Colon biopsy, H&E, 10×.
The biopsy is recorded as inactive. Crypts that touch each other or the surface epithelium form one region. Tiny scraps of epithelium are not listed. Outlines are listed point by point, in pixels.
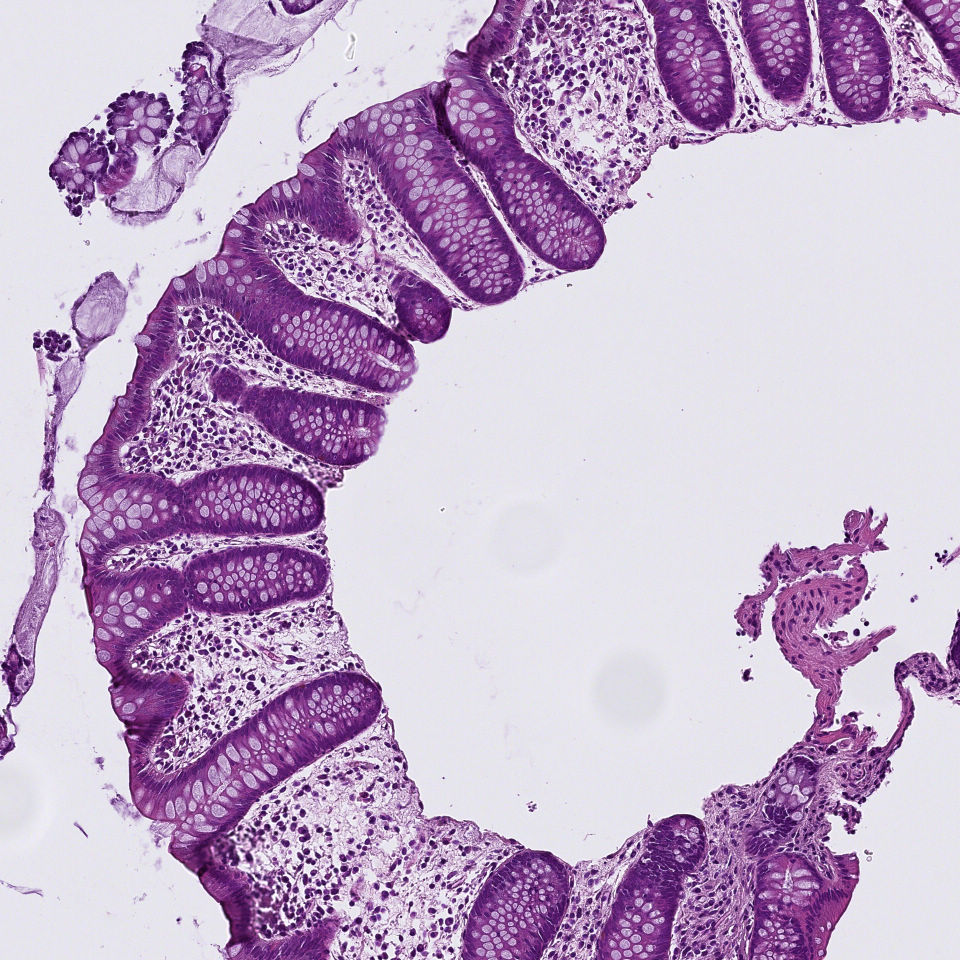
Epithelium:
(167, 98) (145, 91) (121, 95) (107, 118) (111, 142) (105, 145) (85, 131) (73, 133) (50, 166) (51, 177) (88, 201) (125, 188) (137, 169) (138, 151) (159, 144) (171, 128) (174, 111)
(534, 0) (496, 0) (466, 49) (447, 59) (441, 81) (346, 119) (304, 156) (293, 177) (234, 216) (213, 258) (171, 280) (137, 336) (132, 377) (79, 476) (77, 494) (89, 511) (78, 542) (97, 660) (110, 675) (111, 704) (125, 728) (130, 796) (144, 817) (159, 824) (159, 834) (169, 837) (172, 856) (221, 907) (229, 924) (226, 959) (330, 958) (338, 927) (332, 918) (283, 940) (262, 939) (249, 887) (214, 857) (213, 847) (265, 794) (367, 730) (383, 698) (360, 673) (308, 680) (273, 699) (188, 767) (159, 771) (152, 749) (190, 692) (175, 673) (144, 672) (135, 665) (134, 650) (189, 610) (247, 615) (312, 600) (330, 574) (317, 555) (278, 544) (209, 553) (183, 569) (119, 571) (113, 558) (127, 547) (173, 535) (306, 533) (325, 518) (325, 499) (302, 475) (269, 465) (229, 465) (181, 482) (130, 473) (122, 448) (144, 423) (153, 387) (179, 355) (181, 316) (193, 305) (221, 308) (271, 353) (301, 369) (387, 395) (411, 384) (417, 360) (404, 337) (354, 307) (307, 295) (265, 252) (265, 232) (277, 222) (305, 223) (345, 245) (361, 238) (362, 225) (344, 190) (350, 162) (373, 171) (440, 269) (479, 304) (515, 297) (525, 269) (479, 186) (456, 164) (454, 148) (484, 174) (509, 225) (537, 257) (568, 272) (598, 262) (607, 242) (603, 226) (548, 164) (521, 145) (514, 113) (490, 77)
(197, 42) (190, 45) (183, 55) (186, 90) (178, 116) (177, 141) (205, 150) (216, 140) (227, 122) (231, 104) (224, 68) (216, 63) (214, 54) (206, 45)
(277, 0) (286, 12) (293, 15) (306, 13) (325, 0)
(642, 0) (653, 19) (656, 65) (669, 98) (696, 127) (722, 127) (735, 114) (736, 85) (707, 0)
(740, 0) (742, 35) (766, 91) (786, 106) (798, 102) (814, 57) (805, 0)
(818, 0) (819, 38) (831, 97) (845, 116) (873, 122) (888, 107) (893, 60) (883, 29) (866, 0)
(903, 0) (959, 81) (959, 0)
(210, 381) (217, 397) (251, 414) (272, 436) (338, 467) (357, 465) (373, 456) (388, 419) (383, 407) (367, 401) (250, 385) (230, 369)
(401, 271) (391, 283) (401, 324) (421, 342) (431, 343) (441, 339) (449, 329) (452, 318) (449, 302) (430, 283) (412, 272)
(805, 757) (792, 758) (778, 771) (743, 833) (742, 845) (755, 867) (748, 959) (823, 959) (860, 879) (860, 862) (853, 852) (833, 853) (833, 871) (825, 877) (802, 855) (778, 851) (802, 825) (820, 790) (821, 768)
(565, 864) (540, 850) (520, 852) (505, 862) (471, 908) (461, 959) (541, 959) (570, 903)
(702, 820) (676, 814) (654, 827) (640, 858) (618, 886) (597, 942) (596, 959) (670, 959) (673, 921) (684, 881) (708, 849)
Epithelium makes up about 45% of the tissue, in 13 regions, 9 cut by the border.